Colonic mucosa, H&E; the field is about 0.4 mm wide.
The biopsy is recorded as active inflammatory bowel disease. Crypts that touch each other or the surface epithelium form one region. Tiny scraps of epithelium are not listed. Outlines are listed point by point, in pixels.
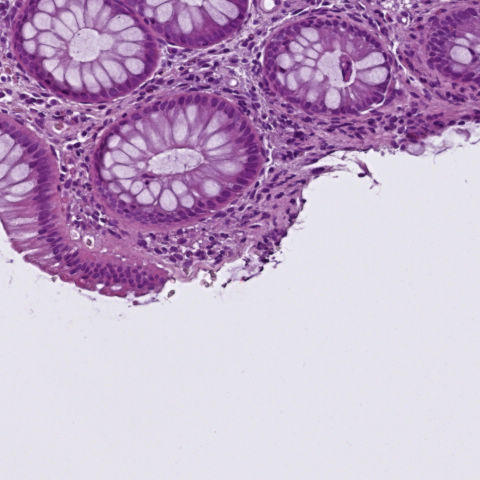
Epithelium:
0,114 0,221 12,247 42,271 103,296 160,293 170,277 152,255 65,218 48,146
11,43 42,86 102,104 151,75 160,55 156,35 187,48 212,46 241,30 250,0 28,0
242,109 213,94 169,93 126,113 92,153 97,197 124,226 144,231 187,226 236,202 265,155
266,46 264,75 273,89 314,115 358,116 383,101 396,82 393,54 374,34 343,17 292,21
435,15 425,30 422,52 426,63 447,79 479,86 479,3
Epithelium makes up about 55% of the tissue, in 5 regions, 3 cut by the border.